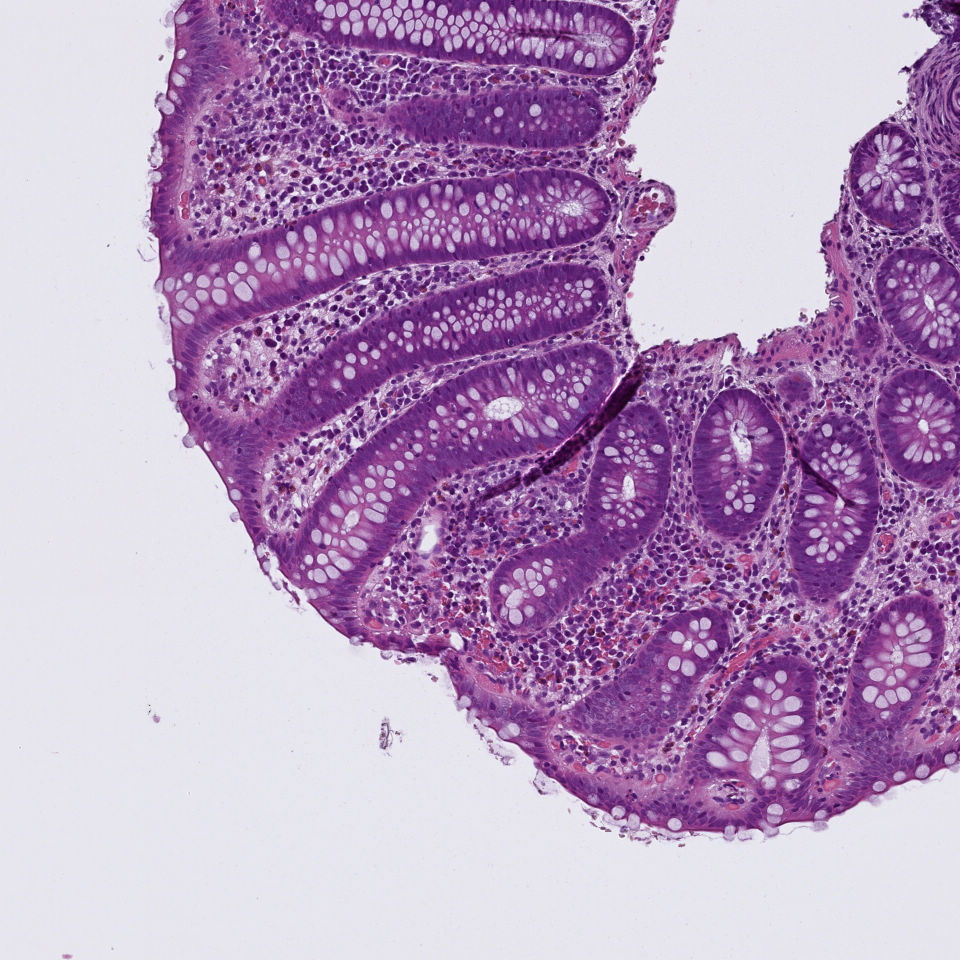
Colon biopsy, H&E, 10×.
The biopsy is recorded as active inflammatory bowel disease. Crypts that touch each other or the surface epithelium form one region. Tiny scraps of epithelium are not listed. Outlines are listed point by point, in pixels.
Epithelium makes up about 55% of the tissue, in 12 regions, 5 cut by the border.
Epithelium:
180,4 159,111 161,162 152,167 157,279 171,329 171,395 189,435 220,476 261,564 274,557 279,571 353,644 439,658 460,709 517,746 568,792 636,828 730,839 789,823 822,824 897,786 959,765 959,729 927,743 911,728 946,641 942,612 918,595 886,606 859,643 844,716 831,738 840,780 829,794 814,787 825,757 815,737 817,679 811,666 796,657 775,656 749,673 674,776 653,787 568,768 552,750 557,723 609,744 649,748 661,741 725,652 730,626 722,610 703,607 675,616 623,675 566,710 480,686 448,643 375,634 362,609 364,587 433,488 452,474 562,443 593,418 614,386 612,356 592,343 483,365 447,381 361,447 329,480 296,532 270,526 265,518 271,456 395,375 589,325 608,300 606,280 593,267 550,264 442,291 343,336 265,405 242,413 216,408 204,398 206,352 233,326 386,268 586,241 605,228 612,206 595,180 576,171 531,170 437,179 343,202 257,233 197,241 180,216 189,132 211,94 247,61 218,26 212,0; excluding 489,415 489,405 498,399 509,399 521,404 521,408 518,411 512,412 506,418 497,418
266,1 268,14 289,30 322,38 335,46 480,65 522,65 590,77 609,76 629,61 636,41 631,25 622,16 581,2
605,112 599,100 584,90 504,88 462,97 413,99 394,106 385,125 394,135 429,145 454,142 553,150 591,140 601,130
880,124 856,147 849,184 866,216 882,226 909,230 920,222 929,194 925,164 903,128
896,251 883,262 875,279 883,316 898,339 919,356 942,365 956,361 959,272 930,249
959,172 945,182 939,201 942,225 959,249
779,380 776,390 780,396 788,402 797,404 806,401 810,397 811,384 801,373 787,373
864,318 855,328 854,346 857,356 864,361 868,361 881,346 884,334 882,328 876,321 870,318
911,369 883,389 876,425 892,466 912,482 938,488 959,469 959,399 934,374
654,406 638,404 624,411 598,444 583,530 569,539 526,547 499,567 489,585 492,616 502,628 521,633 552,622 612,562 639,546 656,528 671,487 673,443
743,388 724,391 709,407 692,452 700,515 711,532 728,540 745,535 765,517 786,459 776,418 759,396
836,414 816,422 803,441 802,484 788,536 798,594 819,606 853,582 881,505 878,469 853,420